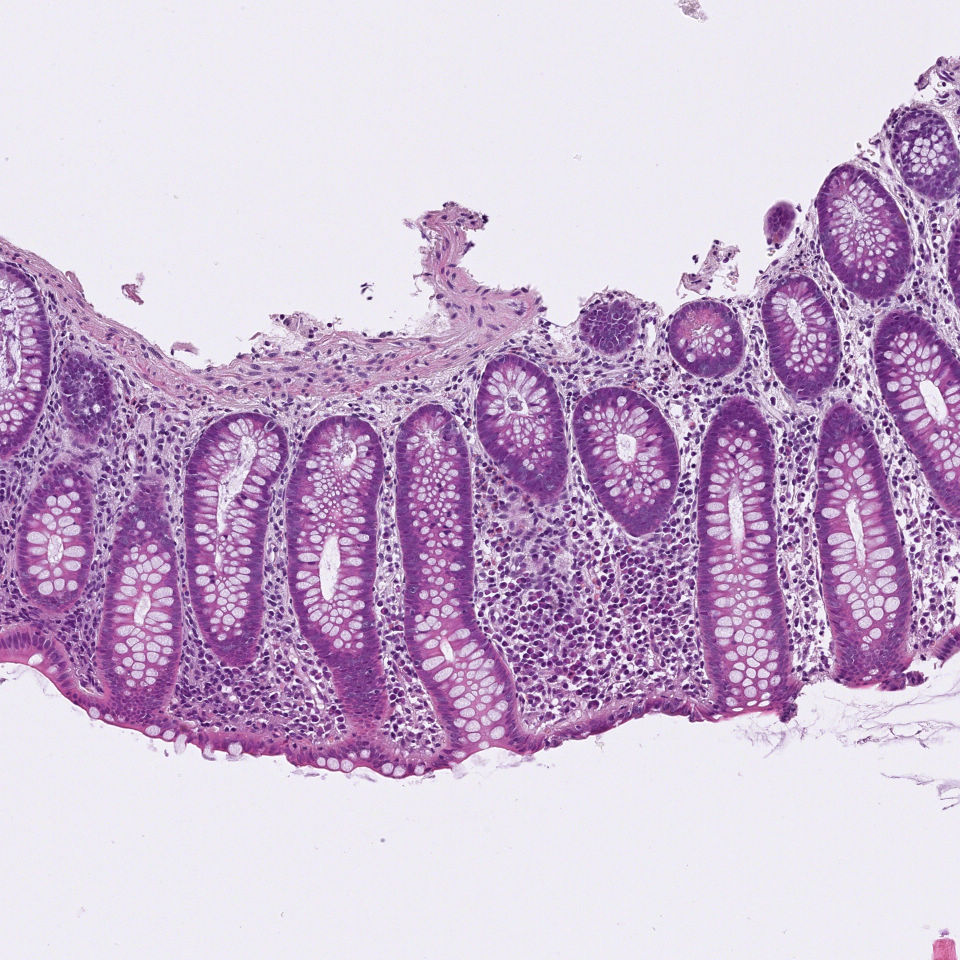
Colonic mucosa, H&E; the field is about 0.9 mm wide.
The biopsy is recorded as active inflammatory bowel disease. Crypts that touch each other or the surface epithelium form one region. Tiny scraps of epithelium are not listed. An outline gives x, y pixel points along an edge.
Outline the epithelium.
916,106 896,127 891,155 905,183 918,194 932,200 950,198 959,184 959,150 954,135 936,111
783,202 774,206 769,211 765,220 766,233 769,237 778,242 782,241 789,235 795,217 792,208
847,163 832,171 816,199 819,240 837,277 857,295 875,300 892,294 903,282 912,258 912,241 900,209 881,182 862,167
959,221 948,246 947,277 959,311
0,261 0,457 7,457 28,440 43,410 53,342 40,291 20,269
74,351 58,379 62,412 72,440 91,445 115,410 114,383 102,365 89,355
503,354 487,365 475,401 478,436 511,479 550,506 569,472 563,406 553,380 541,368 517,355
626,301 598,305 586,312 579,324 582,340 608,356 630,349 640,325 635,310
686,303 668,328 667,342 678,363 703,378 719,378 734,371 746,349 737,317 712,299
789,275 765,297 762,321 774,371 794,397 808,400 832,384 843,356 842,334 816,283
896,311 873,342 878,385 931,489 959,517 959,362 927,321; excluding 924,380 932,382 942,396 947,410 946,418 942,422 939,422 927,409 920,391 920,383
774,443 761,412 738,397 719,410 701,450 696,597 710,681 703,701 660,695 564,727 525,725 508,668 476,619 470,456 457,421 439,404 415,411 395,446 404,635 445,733 435,753 425,745 393,743 384,731 387,679 374,588 385,455 378,433 355,416 331,416 310,432 285,503 288,588 303,636 332,672 351,726 345,739 306,746 195,730 167,712 184,618 164,493 150,477 137,486 115,532 93,665 98,691 84,691 79,665 33,627 0,634 0,663 38,671 93,720 192,744 208,760 215,751 232,761 244,754 284,755 297,767 346,774 365,767 397,780 432,778 492,747 531,756 646,714 715,723 759,712 784,723 795,714 803,687 778,581; excluding 336,537 340,565 337,570 337,581 334,587 333,596 331,599 326,600 321,590 320,560 328,539 330,537; excluding 734,496 738,496 742,504 743,537 738,543 733,538 729,501
69,455 29,496 15,549 22,589 53,615 80,597 95,550 93,486
258,412 228,415 201,436 183,493 195,615 215,654 237,668 260,649 270,506 290,454 283,428; excluding 243,466 248,473 242,482 241,490 231,499 224,512 223,521 225,528 222,532 219,532 217,515 220,500 220,486 224,483 224,479 231,471 237,467
601,388 574,412 577,449 604,508 627,532 641,536 667,517 681,471 679,449 669,424 645,397 626,387; excluding 618,434 630,435 636,440 636,452 633,458 628,462 625,462 619,457 617,443
838,404 821,427 814,510 835,677 852,689 899,691 923,682 909,669 912,578 879,445 863,418; excluding 851,500 856,502 854,511 858,515 862,526 862,542 865,549 864,559 862,561 858,558 858,549 850,528 850,521 846,511 847,505
959,625 951,629 932,650 931,656 936,658 941,666 959,652
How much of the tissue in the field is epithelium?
About 50%.